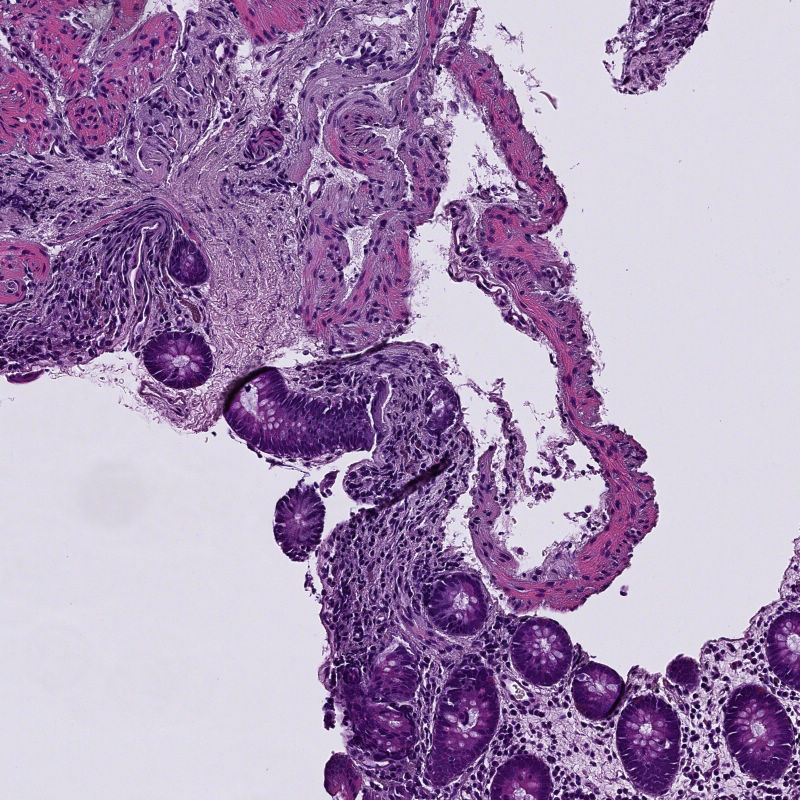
Colon biopsy, H&E, 10×.
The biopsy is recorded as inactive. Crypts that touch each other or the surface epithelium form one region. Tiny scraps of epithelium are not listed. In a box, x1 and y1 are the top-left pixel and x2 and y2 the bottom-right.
Epithelium makes up about 15% of the tissue, in 17 regions, 3 cut by the border.
Epithelium:
x1=169 y1=237 x2=210 y2=286
x1=143 y1=331 x2=215 y2=390
x1=222 y1=367 x2=390 y2=459
x1=421 y1=375 x2=462 y2=437
x1=274 y1=487 x2=326 y2=559
x1=423 y1=572 x2=489 y2=637
x1=511 y1=618 x2=574 y2=687
x1=766 y1=611 x2=799 y2=692
x1=324 y1=754 x2=383 y2=799
x1=359 y1=704 x2=418 y2=761
x1=370 y1=646 x2=419 y2=702
x1=427 y1=666 x2=501 y2=785
x1=490 y1=754 x2=553 y2=799
x1=572 y1=661 x2=628 y2=721
x1=616 y1=695 x2=681 y2=796
x1=668 y1=658 x2=700 y2=690
x1=724 y1=684 x2=794 y2=781